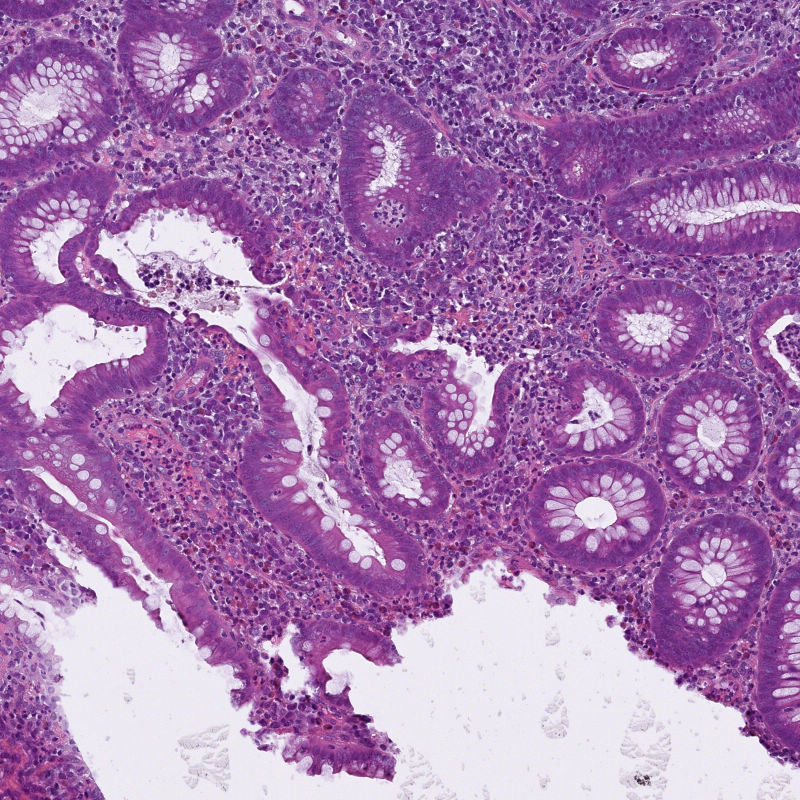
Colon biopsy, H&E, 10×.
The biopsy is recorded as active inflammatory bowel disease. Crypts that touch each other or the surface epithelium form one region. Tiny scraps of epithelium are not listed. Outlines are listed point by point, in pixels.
Epithelium:
98,54 50,38 25,49 0,73 0,179 35,178 60,161 91,153 118,122 118,93; excluding 65,91 60,110 54,118 34,126 26,126 21,122 22,101 30,94 43,93 46,90
0,10 22,20 42,21 67,12 80,0 0,0
126,0 118,56 143,118 187,134 242,103 251,70 245,58 224,49 218,34 237,0
314,68 289,73 279,83 270,104 274,129 283,140 298,147 312,145 327,129 338,107 332,80
370,85 343,120 340,202 356,247 399,268 453,221 481,212 499,183 490,169 441,157 429,124 390,90
799,23 795,43 748,81 649,114 552,121 540,150 556,190 575,200 615,190 604,207 606,227 646,251 694,257 799,247 797,210 687,220 690,212 732,212 746,202 799,206 799,169 744,162 745,153 799,127; excluding 733,162 733,164 728,167 701,169 695,172 684,172 676,175 668,175 665,177 661,177 652,181 647,181 635,186 630,185 630,182 638,174 642,173 646,169 651,167 659,167 660,168 668,165 675,165 679,163 683,163 687,161 695,161 708,158 716,158 720,160 731,160
561,7 569,13 578,16 589,17 595,14 598,8 605,1 608,0 557,0
719,30 707,18 692,16 622,29 601,49 599,65 624,88 661,92 693,77 709,61
20,194 0,218 0,269 16,293 0,308 0,481 115,586 140,600 161,629 159,608 150,607 149,595 136,583 133,559 98,518 116,526 151,572 170,585 178,616 198,649 208,652 206,662 231,668 241,683 231,689 231,702 238,707 251,699 255,686 250,652 229,638 189,562 125,487 113,456 91,433 96,410 107,400 152,388 169,354 164,313 141,304 116,264 97,251 102,231 115,236 150,213 185,211 235,236 254,276 276,283 280,278 265,270 276,231 263,211 222,184 199,177 140,192 108,220 105,210 117,184 111,172 92,166; excluding 40,473 41,472 49,473 60,484 65,486 77,498 78,503 74,506 72,505 63,496 53,490 40,476; excluding 145,329 145,347 141,353 79,371 52,403 54,413 42,419 14,382 3,377 4,359 12,345 8,337 18,338 32,322 57,306 73,306 95,320 117,327; excluding 75,220 78,224 76,232 63,245 58,258 58,268 64,280 58,283 51,282 35,264 31,247 35,246 35,242 45,233 54,231 64,220
207,326 207,331 221,331 245,358 255,382 261,423 244,446 240,477 260,513 291,536 322,569 346,584 386,599 417,592 426,578 421,546 386,516 352,477 345,450 350,407 344,384 312,354 293,326 286,305 276,298 255,295 251,299 255,320 252,332 259,348 279,361 314,398 322,426 316,467 344,503 343,510 358,519 354,527 375,544 372,555 361,555 356,560 353,542 310,494 308,483 300,475 305,446 286,397 246,346 222,327
378,333 381,358 423,392 424,425 447,467 470,477 489,470 507,436 510,408 516,399 517,366 510,365 496,382 486,423 470,431 478,405 470,387 457,376 453,357 440,348 423,347 413,352 396,348 399,342 405,345 425,341 431,334 429,326 398,320
585,361 543,390 543,399 554,404 543,422 543,437 559,454 596,460 548,473 536,487 528,517 537,539 554,557 595,571 624,566 642,555 665,522 666,503 645,469 613,458 640,440 646,423 642,400 627,379; excluding 575,508 578,503 587,498 602,498 612,505 616,512 616,520 605,528 589,528 575,513; excluding 594,388 609,404 613,418 594,428 567,432 566,426 579,422 577,417 588,406 585,393 590,388
609,291 597,310 600,342 629,370 662,378 684,369 707,344 711,312 690,288 669,280 628,280; excluding 627,317 629,315 663,316 669,320 672,327 667,333 666,340 658,344 641,343 629,330 630,322
712,371 685,380 668,397 658,423 659,456 686,490 708,496 732,492 750,475 764,436 753,393; excluding 711,418 717,418 722,423 725,432 724,442 716,450 710,447 706,448 698,437 699,425 704,420 709,420
790,294 771,300 755,314 750,324 750,345 759,366 788,397 799,401 799,386 774,357 767,330 783,316 790,315 799,321 799,295
375,416 363,426 360,465 371,492 403,517 437,517 447,507 451,487 406,417 398,412; excluding 396,462 406,462 413,476 420,484 421,492 417,498 409,498 398,492 396,487 391,483 390,478 386,475 386,469
798,426 776,446 767,464 766,480 772,493 788,508 799,513
0,554 0,632 8,640 14,641 17,648 27,654 28,661 49,675 57,674 60,671 60,661 50,648 46,650 40,634 32,633 30,623 7,604 8,596 1,593 0,586 7,585 13,591 22,594 29,592 31,600 47,602 61,618 71,615 72,610 23,565
305,623 293,637 292,649 309,670 312,686 324,700 339,708 352,708 350,688 345,685 340,691 327,690 327,683 332,680 332,676 323,661 335,650 355,652 380,666 389,666 399,660 399,653 391,640 361,625 342,624 330,619
749,519 709,516 685,527 670,545 652,593 659,664 678,670 709,665 747,628 773,566 765,532
799,561 778,584 761,628 754,696 768,729 799,753
282,751 289,763 295,763 311,776 319,776 327,771 333,774 344,771 356,777 388,781 395,774 396,760 381,750 371,751 348,744 332,745 311,738 302,742 288,742
Epithelium makes up about 45% of the tissue, in 22 regions, 10 cut by the border.